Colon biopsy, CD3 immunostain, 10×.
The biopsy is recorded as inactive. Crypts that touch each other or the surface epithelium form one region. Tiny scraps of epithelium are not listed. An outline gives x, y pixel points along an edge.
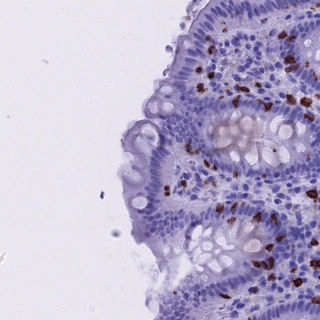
Epithelium makes up about 65% of the tissue, in 3 regions, 3 cut by the border.
Epithelium:
319,0 209,2 174,43 142,118 126,132 121,182 132,234 165,276 153,319 217,319 221,304 292,251 296,226 278,208 247,199 186,203 172,197 176,164 188,157 241,177 286,180 319,171 318,117 277,101 216,96 202,84 204,65 226,33 318,6
290,28 281,37 278,51 288,70 319,93 319,19
319,300 293,300 243,319 319,319